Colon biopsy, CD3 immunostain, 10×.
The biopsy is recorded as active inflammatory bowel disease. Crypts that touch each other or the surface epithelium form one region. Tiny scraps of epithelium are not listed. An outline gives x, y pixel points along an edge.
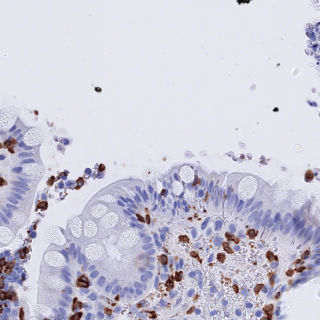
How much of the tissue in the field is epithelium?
About 50%.
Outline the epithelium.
0,111 0,147 10,157 5,188 0,196 0,247 5,247 31,217 45,166 40,156 42,144 34,139 37,128 19,115 9,123
317,200 250,172 208,171 191,162 145,179 118,179 94,194 64,227 57,226 65,241 52,241 44,252 34,314 22,299 15,299 9,319 69,319 79,272 117,303 143,298 152,288 158,263 157,245 143,221 148,211 177,221 212,212 294,246 300,260 287,289 297,289 319,278